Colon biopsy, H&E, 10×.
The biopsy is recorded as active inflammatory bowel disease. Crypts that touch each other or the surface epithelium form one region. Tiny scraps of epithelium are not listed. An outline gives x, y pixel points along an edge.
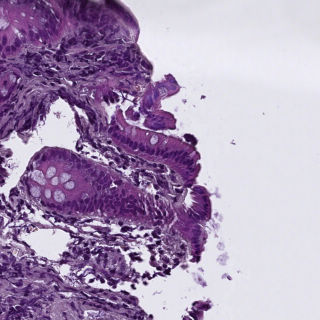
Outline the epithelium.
0,63 1,106 8,102 14,101 17,98 22,87 21,76 17,68 8,64
0,57 52,44 80,26 100,29 119,20 133,30 140,25 121,0 0,0
65,88 60,97 71,107 83,110 94,131 130,154 165,164 180,180 182,196 175,224 198,260 205,250 213,205 209,192 197,180 202,167 195,145 175,134 174,115 162,107 163,100 180,90 175,77 169,74 150,85 138,111 132,107 124,110 119,105 119,95 109,85 85,90
20,180 30,199 55,213 139,224 159,221 165,214 152,196 69,149 45,147 30,160
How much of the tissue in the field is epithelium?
About 40%.